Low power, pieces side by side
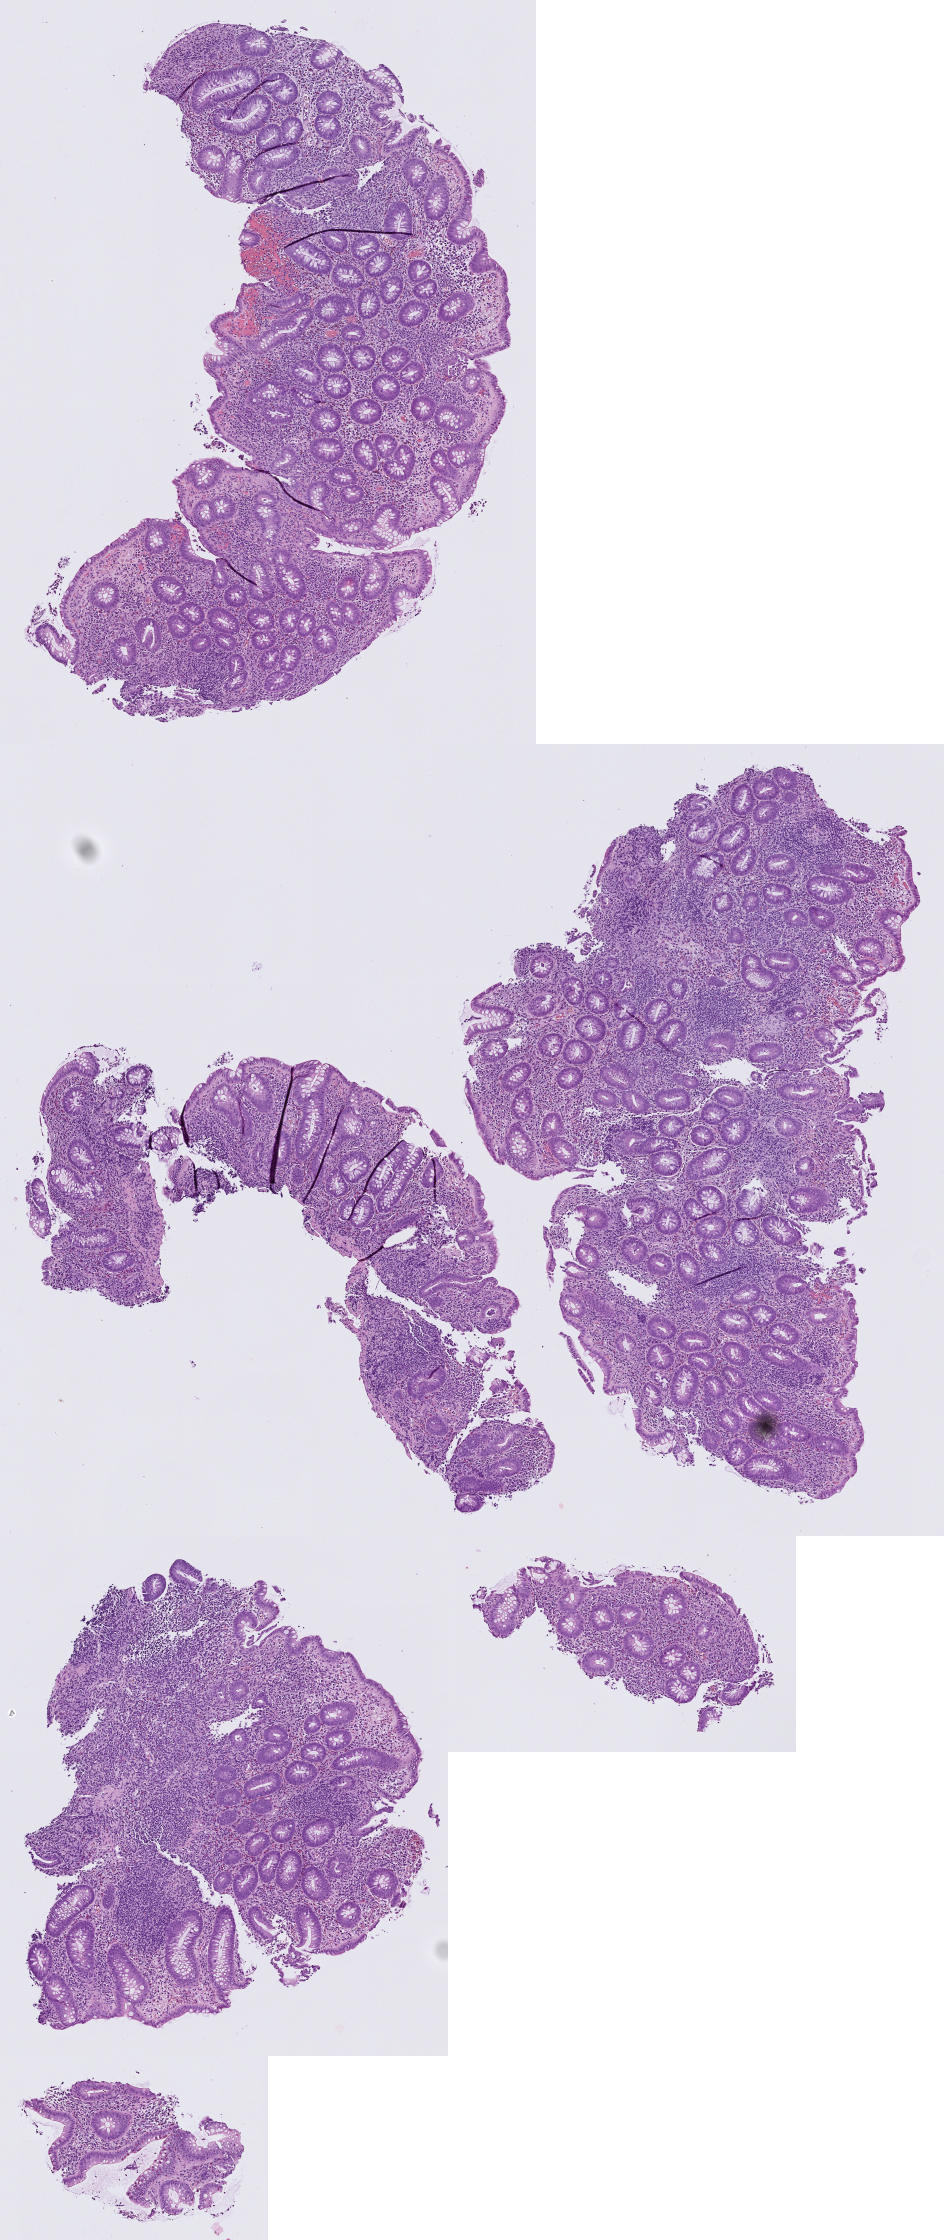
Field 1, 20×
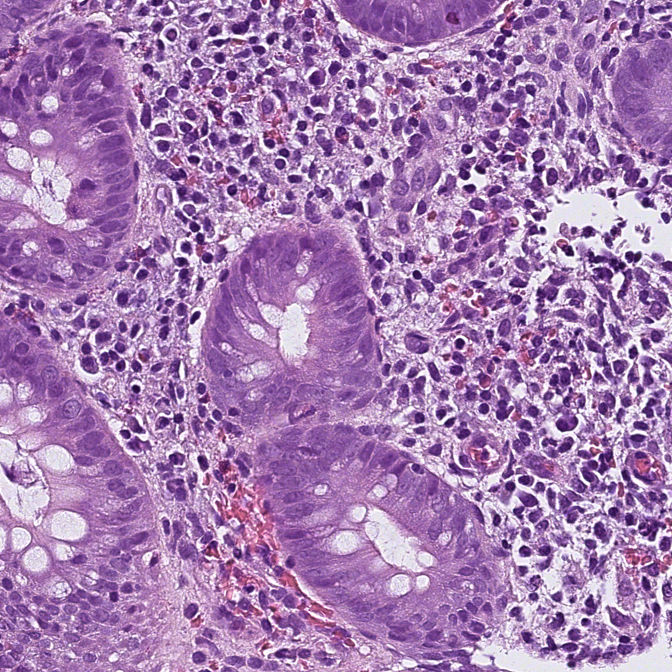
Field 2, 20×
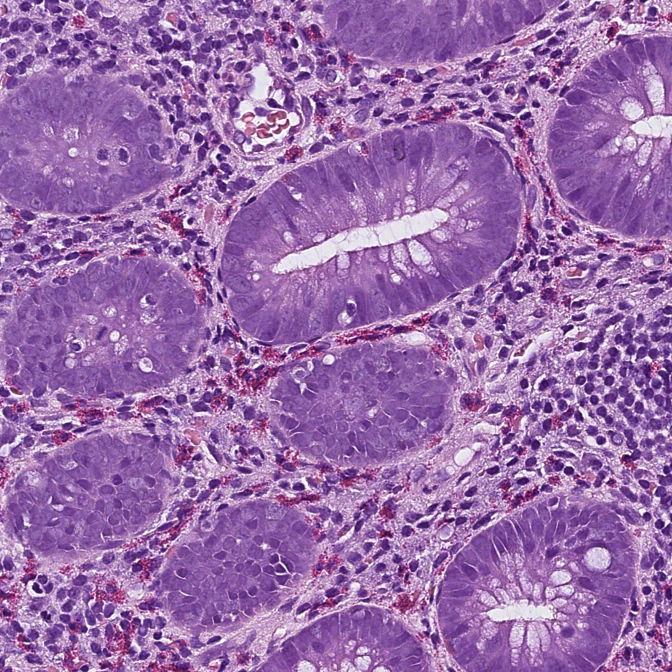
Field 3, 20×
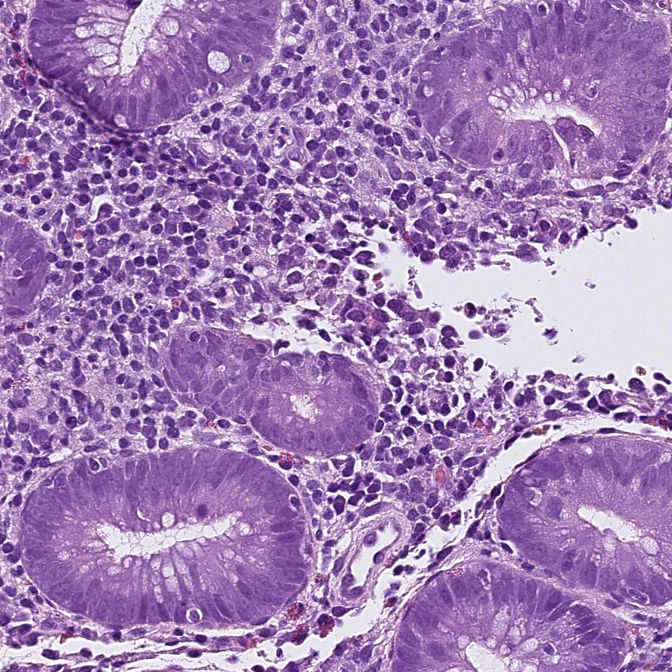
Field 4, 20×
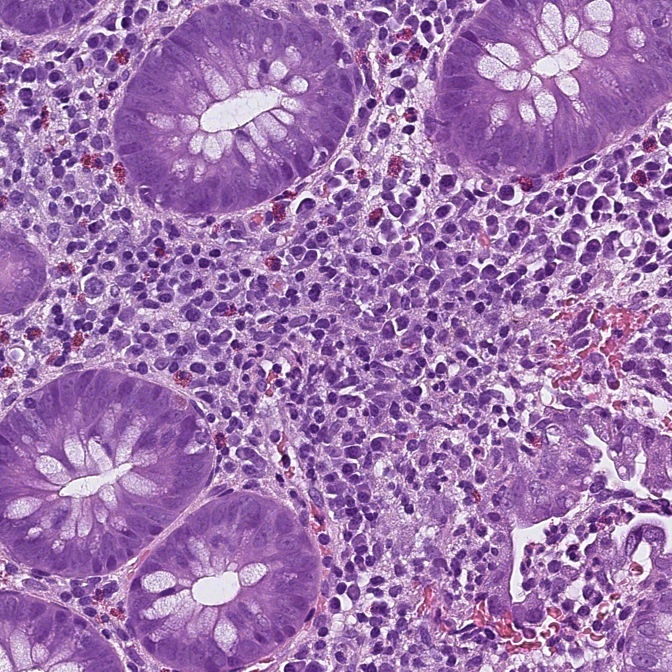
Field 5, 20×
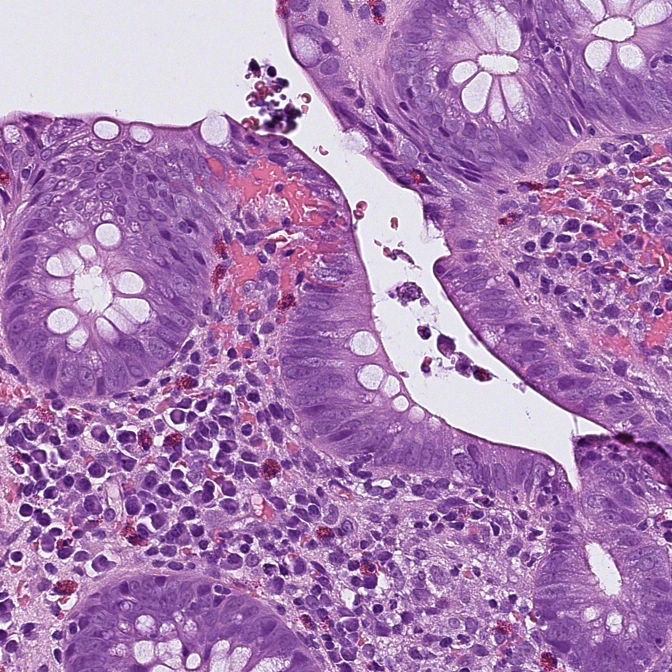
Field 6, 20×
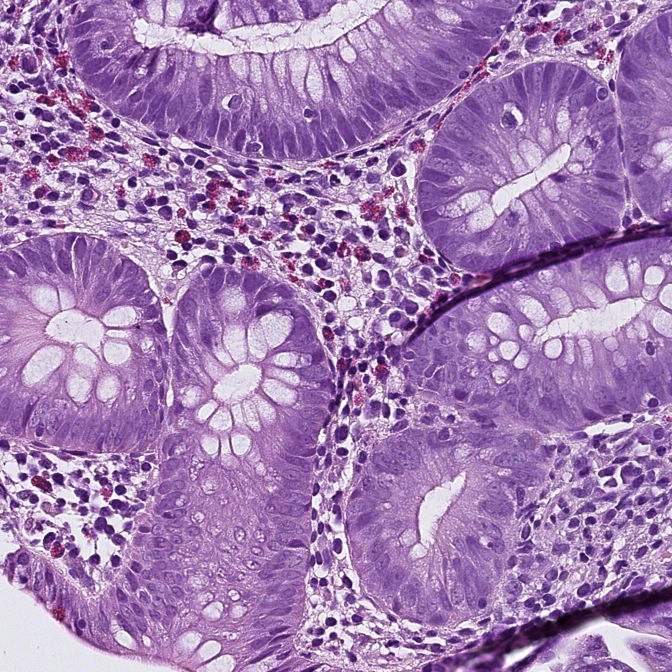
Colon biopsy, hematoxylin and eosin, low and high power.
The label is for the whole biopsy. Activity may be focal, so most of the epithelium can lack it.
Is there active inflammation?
Colonic mucosa with active inflammation (intraepithelial neutrophils), in inflammatory bowel disease.